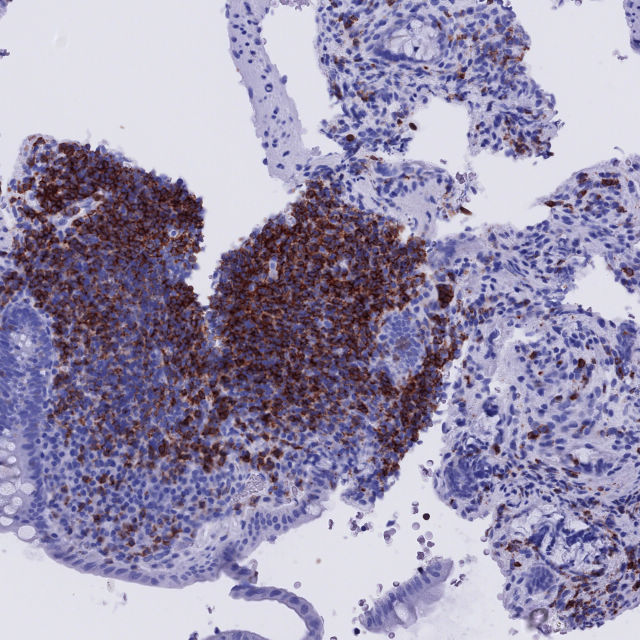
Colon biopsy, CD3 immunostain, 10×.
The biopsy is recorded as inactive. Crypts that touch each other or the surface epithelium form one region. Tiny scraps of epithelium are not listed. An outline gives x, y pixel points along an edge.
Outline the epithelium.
(449, 36) (435, 16) (411, 12) (378, 30) (367, 51) (383, 61) (435, 66) (449, 56)
(9, 312) (0, 327) (0, 533) (14, 533) (28, 543) (38, 540) (52, 559) (82, 573) (143, 585) (182, 588) (195, 582) (214, 581) (224, 573) (238, 582) (231, 590) (232, 597) (282, 604) (304, 623) (306, 632) (301, 639) (322, 639) (324, 621) (311, 604) (284, 589) (256, 587) (257, 571) (238, 563) (262, 541) (275, 542) (281, 535) (318, 519) (337, 488) (337, 470) (320, 459) (302, 499) (284, 508) (261, 507) (220, 522) (211, 532) (208, 545) (170, 571) (122, 567) (99, 558) (81, 545) (71, 545) (48, 522) (39, 449) (39, 423) (47, 384) (45, 372) (51, 361) (53, 343) (34, 310) (16, 307)
(400, 312) (388, 322) (384, 332) (392, 359) (405, 373) (410, 371) (421, 357) (425, 344) (425, 331) (417, 317) (409, 312)
(457, 458) (445, 468) (445, 478) (450, 491) (456, 497) (467, 499) (475, 493) (476, 482) (470, 472) (468, 463) (463, 458)
(453, 561) (437, 556) (419, 567) (415, 576) (376, 600) (359, 619) (361, 626) (374, 634) (387, 634) (415, 624) (443, 597) (454, 570)
(536, 561) (526, 569) (523, 575) (523, 584) (526, 590) (532, 595) (541, 595) (556, 584) (557, 575) (552, 567) (544, 562)
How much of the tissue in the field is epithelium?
About 10%.